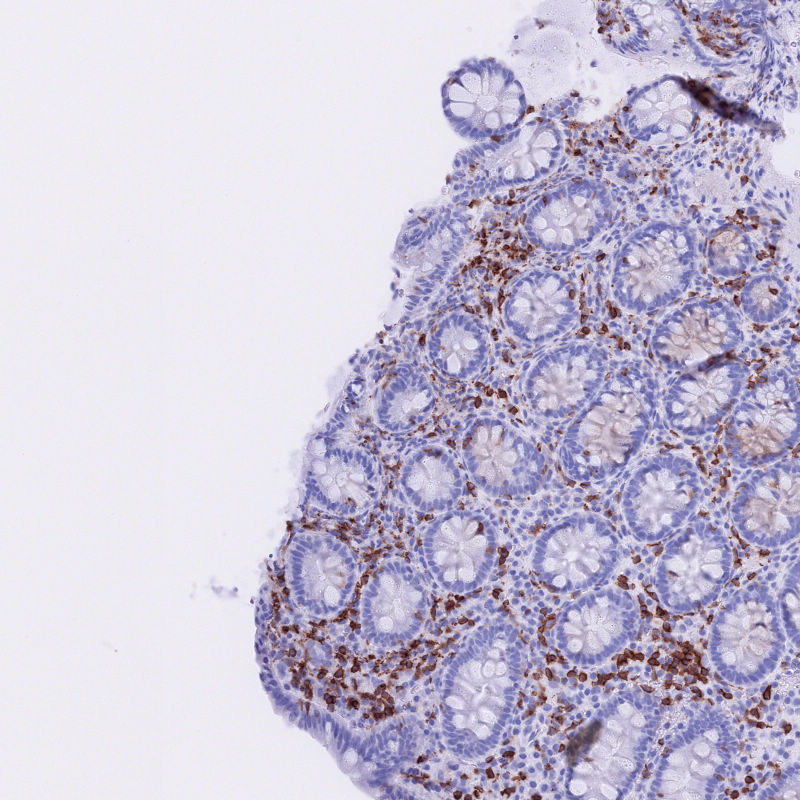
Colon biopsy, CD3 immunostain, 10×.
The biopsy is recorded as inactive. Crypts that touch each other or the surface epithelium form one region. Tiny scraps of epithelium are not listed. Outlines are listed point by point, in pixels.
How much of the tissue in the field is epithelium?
About 50%.
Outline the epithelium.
(580, 95) (572, 92) (555, 100) (530, 119) (523, 85) (510, 68) (492, 58) (466, 62) (443, 84) (444, 116) (472, 146) (458, 152) (452, 162) (452, 172) (445, 179) (448, 202) (410, 219) (395, 242) (394, 259) (412, 270) (402, 323) (421, 314) (472, 244) (473, 212) (496, 193) (530, 184) (557, 165) (563, 136) (556, 123) (571, 120) (582, 111)
(603, 37) (604, 45) (624, 57) (690, 60) (693, 69) (719, 67) (701, 47) (676, 0) (629, 0) (623, 9) (627, 17) (623, 34)
(682, 76) (666, 74) (632, 91) (620, 115) (634, 139) (645, 145) (669, 144) (686, 139) (699, 127) (700, 94)
(682, 0) (707, 20) (727, 19) (746, 11) (766, 12) (769, 7) (768, 0)
(607, 189) (592, 180) (576, 178) (545, 194) (523, 220) (527, 239) (532, 246) (547, 252) (575, 252) (586, 247) (613, 221) (616, 208)
(685, 225) (656, 222) (628, 238) (615, 256) (611, 280) (619, 303) (637, 314) (648, 314) (683, 295) (696, 274) (698, 257) (696, 238)
(725, 223) (710, 231) (706, 241) (706, 258) (710, 270) (715, 274) (737, 276) (742, 274) (755, 258) (755, 244) (742, 228) (733, 223)
(368, 349) (357, 356) (327, 411) (327, 420) (309, 436) (300, 485) (305, 498) (341, 515) (352, 515) (372, 501) (378, 483) (371, 459) (344, 441) (370, 394) (368, 366) (372, 353)
(409, 364) (391, 368) (376, 404) (379, 422) (391, 432) (410, 431) (437, 409) (437, 397) (430, 383)
(453, 314) (431, 332) (429, 356) (444, 375) (452, 380) (463, 380) (485, 362) (487, 339) (478, 322) (463, 314)
(554, 271) (534, 271) (522, 276) (503, 298) (507, 325) (514, 335) (530, 344) (552, 340) (569, 328) (577, 316) (576, 288)
(571, 343) (538, 361) (525, 391) (531, 407) (548, 419) (583, 410) (567, 430) (562, 460) (577, 480) (600, 480) (622, 470) (642, 448) (656, 405) (655, 385) (639, 367) (610, 374) (604, 351)
(656, 328) (652, 345) (678, 372) (664, 399) (671, 425) (687, 436) (703, 435) (730, 412) (745, 387) (744, 400) (725, 430) (728, 456) (741, 467) (756, 467) (787, 454) (799, 442) (796, 380) (784, 370) (771, 370) (747, 382) (738, 353) (740, 322) (717, 299) (688, 303)
(776, 275) (764, 274) (755, 277) (743, 287) (740, 303) (744, 312) (754, 322) (771, 322) (788, 309) (788, 285)
(423, 447) (403, 466) (400, 480) (403, 491) (416, 507) (437, 513) (452, 507) (467, 488) (451, 456) (435, 446)
(456, 510) (431, 523) (421, 546) (438, 582) (453, 593) (463, 593) (482, 584) (491, 572) (498, 533) (482, 516)
(473, 423) (465, 434) (463, 452) (478, 486) (490, 496) (504, 499) (539, 493) (548, 474) (543, 449) (499, 419) (483, 418)
(684, 455) (657, 455) (629, 482) (623, 510) (639, 539) (656, 542) (668, 537) (699, 503) (698, 474)
(799, 462) (761, 471) (735, 494) (732, 517) (752, 543) (778, 547) (799, 536)
(264, 581) (252, 599) (255, 626) (253, 648) (259, 666) (258, 678) (274, 713) (287, 719) (288, 726) (295, 726) (317, 740) (332, 754) (351, 781) (371, 797) (430, 799) (407, 789) (398, 779) (403, 767) (414, 761) (422, 745) (420, 722) (401, 717) (382, 728) (353, 730) (328, 710) (290, 694) (277, 681) (272, 664) (270, 631) (275, 587) (272, 582)
(301, 533) (287, 550) (285, 571) (290, 589) (310, 612) (330, 615) (349, 597) (356, 581) (356, 563) (329, 535)
(407, 562) (389, 561) (371, 573) (364, 591) (362, 617) (366, 636) (382, 648) (410, 642) (422, 629) (427, 615) (426, 579)
(501, 619) (480, 628) (463, 644) (442, 681) (443, 734) (448, 748) (465, 761) (482, 758) (496, 747) (522, 703) (527, 675) (525, 638)
(602, 519) (576, 515) (540, 537) (532, 567) (544, 587) (556, 594) (579, 593) (612, 576) (624, 556) (618, 538)
(630, 596) (602, 590) (565, 608) (556, 621) (556, 637) (569, 660) (578, 665) (598, 665) (634, 638) (639, 608)
(710, 523) (689, 526) (668, 545) (658, 564) (656, 585) (661, 599) (678, 612) (709, 606) (730, 579) (730, 544)
(799, 559) (784, 579) (779, 595) (781, 613) (768, 589) (752, 584) (737, 593) (714, 618) (709, 655) (724, 680) (750, 686) (775, 668) (785, 644) (781, 617) (788, 636) (799, 648)
(661, 697) (647, 687) (630, 689) (596, 713) (566, 769) (566, 799) (626, 798) (664, 720)
(723, 712) (706, 709) (666, 746) (647, 799) (714, 799) (739, 748) (734, 727)
(799, 762) (779, 770) (757, 799) (799, 799)